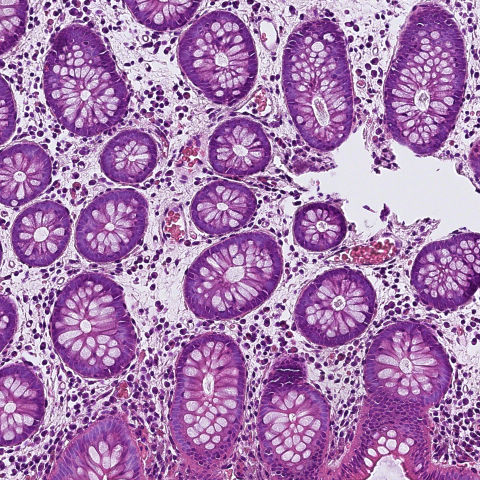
Colonic mucosa, H&E; the field is about 0.4 mm wide.
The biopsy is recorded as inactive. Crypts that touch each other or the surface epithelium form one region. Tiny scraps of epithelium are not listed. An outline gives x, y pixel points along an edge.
Epithelium:
0,75 0,146 12,136 18,120 18,108 12,91
30,0 0,0 0,56 11,51 25,35
70,25 58,34 45,58 43,91 62,126 89,138 120,122 130,98 101,38 87,26
123,1 139,23 151,30 166,32 183,27 203,0
213,11 184,34 178,63 208,99 231,105 246,97 255,84 257,50 249,28 235,14
239,117 226,121 214,131 209,140 208,159 216,172 246,178 268,166 272,148 258,123
314,18 297,27 288,39 282,57 282,90 298,133 311,147 327,153 345,142 352,131 355,88 343,32 328,19
433,3 409,17 384,83 387,131 424,157 441,149 454,129 469,73 458,25
0,152 0,203 9,208 25,207 13,223 11,244 17,258 27,266 38,269 51,265 63,255 72,236 80,254 100,264 118,262 142,242 149,223 149,205 142,194 133,189 115,189 95,198 81,212 73,232 69,213 61,204 40,201 29,205 52,181 50,155 32,142
127,129 105,146 99,154 99,164 111,180 136,184 152,174 159,153 150,135 139,129
217,180 195,196 190,216 207,234 231,236 194,261 185,273 183,294 197,316 227,321 248,314 272,296 284,271 284,259 267,233 238,232 256,214 253,191 234,181
314,202 306,204 296,213 293,235 304,249 322,253 335,249 344,240 348,224 342,211 335,205
479,233 456,233 426,245 418,253 410,283 424,304 441,311 454,310 474,297 479,290
22,364 0,370 0,447 14,447 28,439 43,423 47,409 44,385
0,294 0,353 12,342 19,324 19,314 14,302
90,272 70,281 58,294 50,334 67,366 88,379 105,380 131,363 138,337 121,288 107,276
228,335 197,337 176,362 169,429 185,461 171,479 226,479 222,463 242,428 248,387 244,354
433,332 417,321 400,321 374,340 363,363 366,395 357,433 339,463 326,463 332,411 310,383 299,358 279,360 265,383 257,416 268,478 367,479 378,463 393,458 409,479 479,479 434,461 430,410 448,392 454,372
348,267 333,268 319,275 303,290 296,303 294,318 299,330 320,346 334,348 359,337 377,312 378,298 373,285 362,273
127,421 110,415 93,423 57,458 49,479 146,479 143,457
Epithelium makes up about 55% of the tissue, in 20 regions, 10 cut by the border.